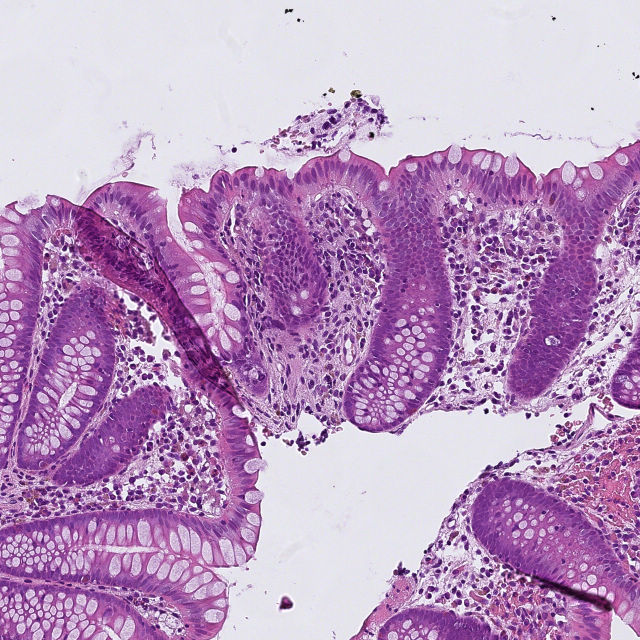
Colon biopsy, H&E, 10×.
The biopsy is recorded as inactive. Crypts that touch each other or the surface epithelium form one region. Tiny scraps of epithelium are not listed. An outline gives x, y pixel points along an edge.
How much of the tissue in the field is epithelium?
About 55%.
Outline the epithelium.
(639, 140) (593, 167) (565, 163) (538, 175) (522, 163) (511, 173) (507, 157) (466, 148) (411, 154) (387, 171) (342, 150) (292, 175) (255, 166) (223, 170) (207, 190) (195, 187) (180, 199) (187, 247) (170, 229) (165, 201) (140, 183) (99, 185) (82, 203) (51, 196) (26, 212) (8, 206) (0, 217) (0, 471) (15, 458) (22, 469) (50, 475) (59, 485) (91, 485) (127, 467) (168, 409) (162, 391) (140, 388) (69, 454) (106, 399) (117, 363) (111, 296) (84, 282) (52, 329) (23, 411) (44, 248) (64, 231) (107, 280) (144, 300) (170, 327) (184, 375) (221, 416) (230, 495) (215, 517) (125, 508) (3, 528) (0, 573) (27, 582) (0, 578) (0, 639) (212, 639) (222, 629) (230, 607) (215, 571) (227, 566) (223, 543) (250, 559) (263, 520) (259, 444) (232, 377) (258, 397) (270, 380) (254, 340) (247, 281) (221, 242) (223, 221) (235, 205) (253, 213) (273, 312) (293, 331) (315, 321) (328, 295) (304, 223) (306, 202) (329, 188) (346, 188) (368, 211) (383, 238) (388, 273) (368, 352) (346, 386) (343, 407) (357, 428) (384, 433) (421, 407) (447, 367) (455, 328) (441, 237) (445, 196) (458, 189) (502, 211) (543, 206) (561, 224) (563, 246) (530, 304) (530, 329) (508, 369) (511, 391) (529, 401) (552, 385) (585, 336) (605, 225) (639, 184); excluding (80, 586) (86, 584) (102, 584) (110, 587) (139, 590) (148, 595) (160, 597) (172, 604) (182, 615) (184, 632) (182, 634) (168, 635) (154, 626) (126, 601) (108, 593) (93, 589) (83, 589)
(639, 323) (631, 341) (631, 348) (611, 382) (611, 395) (621, 406) (633, 410) (639, 410)
(483, 489) (472, 507) (474, 536) (566, 598) (570, 639) (610, 639) (613, 614) (639, 636) (639, 580) (579, 510) (525, 481) (504, 478)
(377, 635) (377, 639) (499, 639) (485, 622) (427, 606) (410, 607) (395, 615)